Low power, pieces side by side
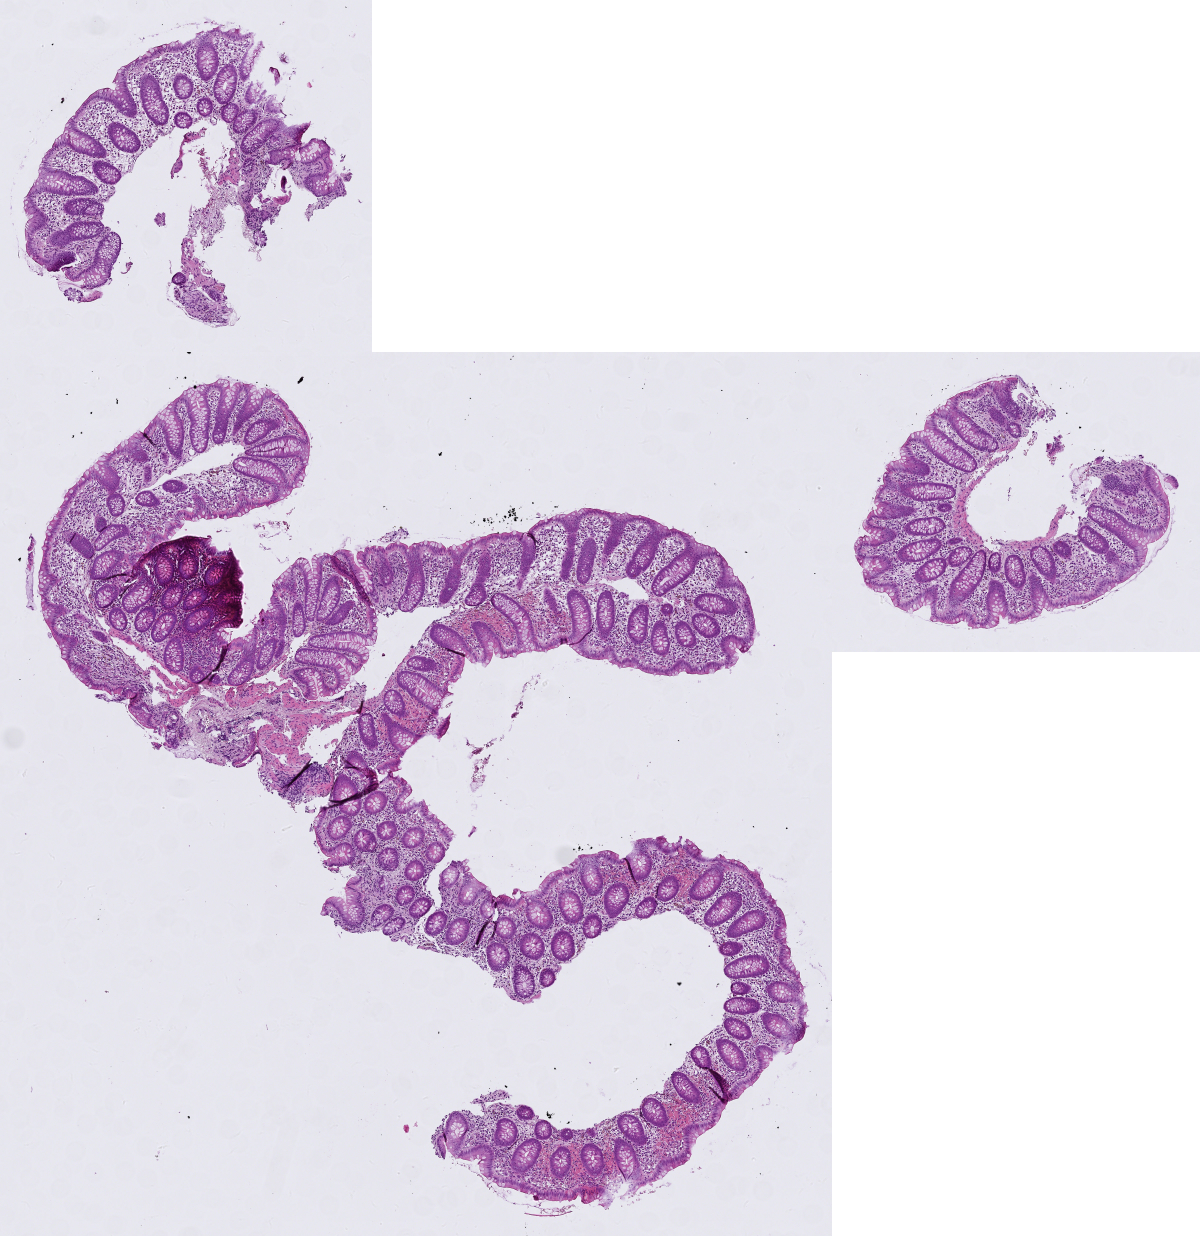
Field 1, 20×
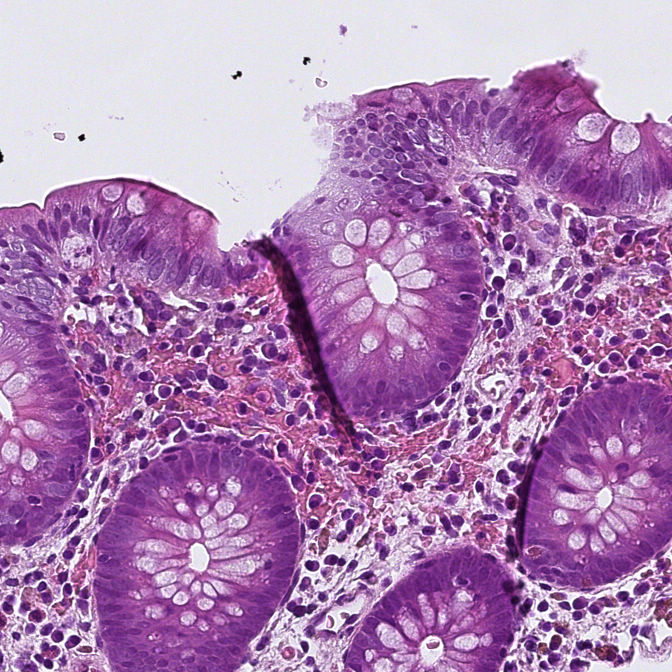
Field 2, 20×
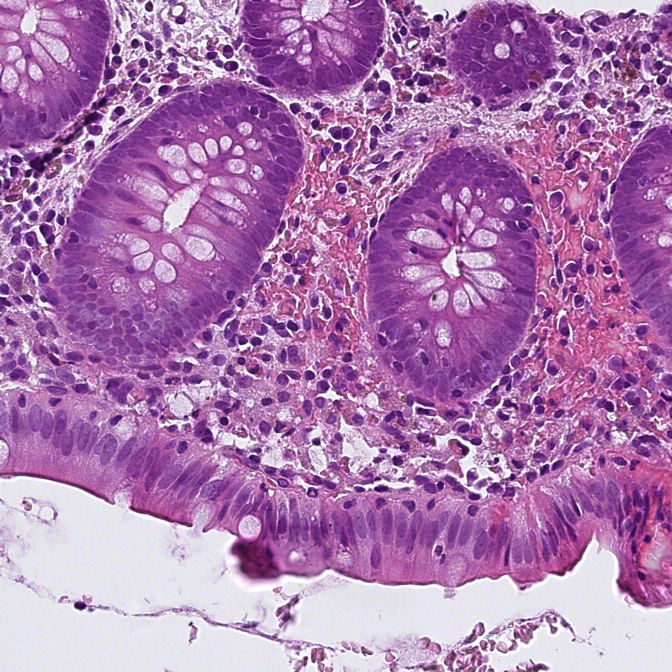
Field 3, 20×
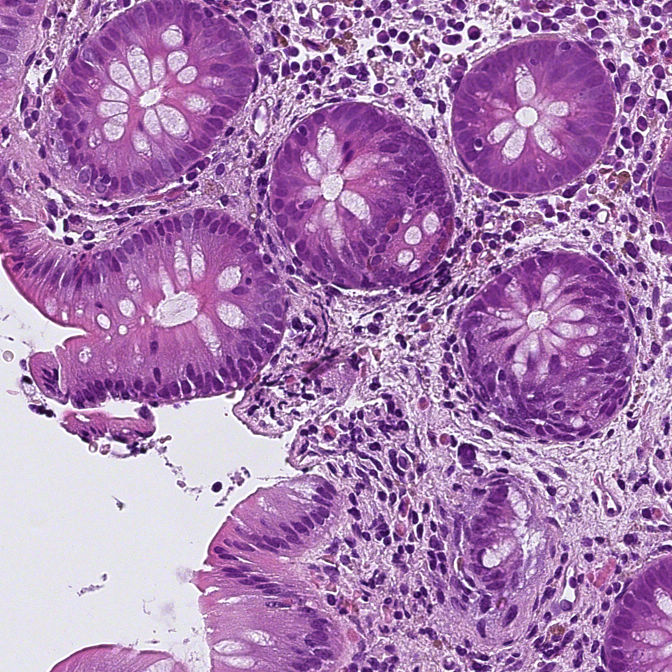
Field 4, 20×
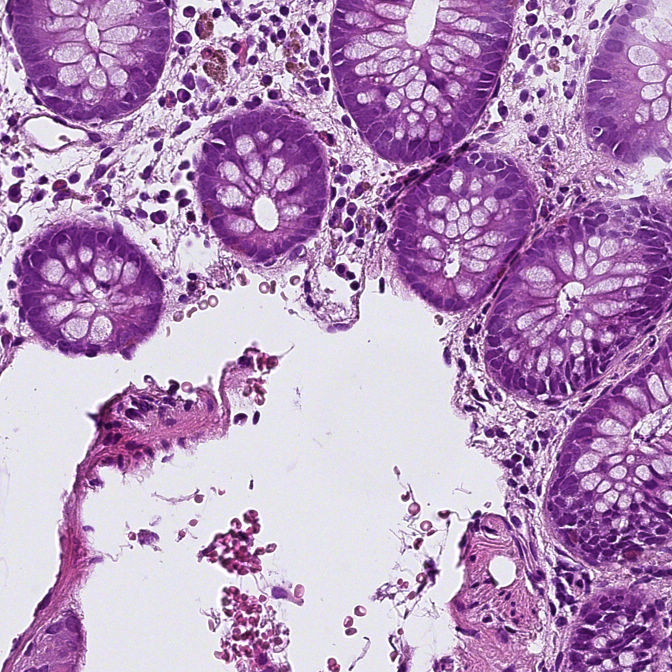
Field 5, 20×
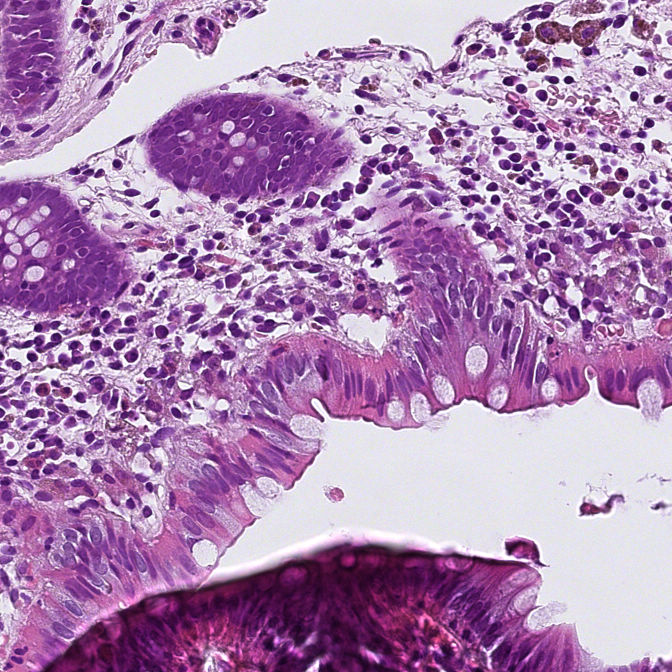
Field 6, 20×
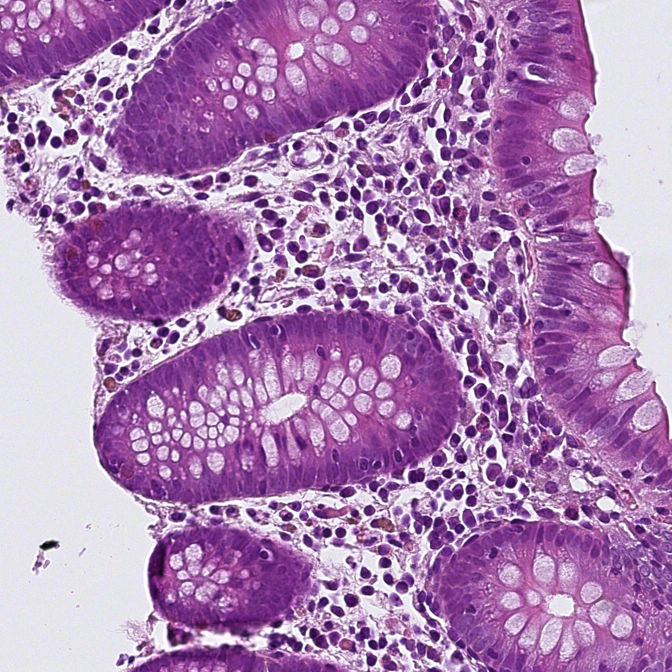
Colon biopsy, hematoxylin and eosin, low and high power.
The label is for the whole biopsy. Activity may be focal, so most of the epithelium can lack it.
Colonic mucosa without active inflammation.